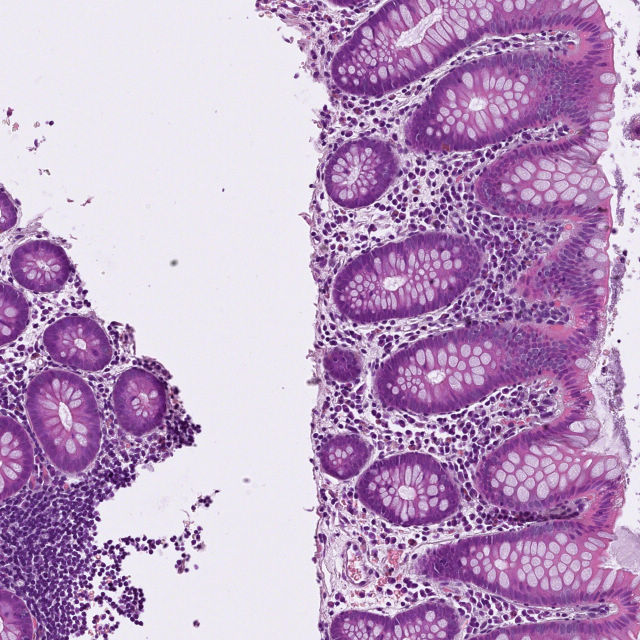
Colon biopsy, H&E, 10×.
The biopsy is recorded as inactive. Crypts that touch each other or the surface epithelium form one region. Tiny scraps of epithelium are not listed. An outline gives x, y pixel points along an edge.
Epithelium:
(391, 0) (356, 29) (332, 61) (333, 80) (347, 93) (378, 97) (399, 90) (484, 37) (570, 32) (577, 41) (561, 52) (514, 51) (455, 68) (405, 128) (409, 146) (422, 153) (471, 151) (555, 122) (574, 128) (573, 136) (508, 152) (476, 185) (479, 200) (491, 211) (566, 223) (565, 238) (529, 270) (520, 286) (528, 299) (562, 300) (572, 312) (571, 324) (544, 328) (483, 323) (436, 334) (395, 353) (379, 371) (375, 389) (385, 405) (433, 416) (469, 406) (501, 387) (550, 381) (561, 394) (558, 416) (493, 451) (478, 470) (478, 486) (495, 505) (522, 513) (588, 497) (589, 506) (579, 517) (557, 516) (429, 550) (416, 571) (429, 580) (475, 584) (537, 607) (609, 603) (615, 608) (599, 620) (505, 626) (469, 639) (638, 639) (639, 577) (608, 565) (627, 469) (618, 455) (593, 450) (603, 435) (589, 380) (605, 334) (613, 266) (607, 252) (614, 227) (613, 194) (598, 160) (607, 148) (615, 88) (621, 82) (614, 35) (598, 0); excluding (442, 10) (440, 19) (434, 22) (426, 29) (421, 40) (418, 43) (415, 43) (409, 46) (397, 45) (397, 41) (402, 33) (409, 31) (417, 26) (423, 19) (432, 15) (436, 9)
(0, 186) (0, 234) (10, 230) (16, 224) (19, 217) (19, 207) (9, 193)
(20, 246) (10, 262) (18, 283) (38, 294) (59, 291) (67, 283) (74, 268) (63, 248) (47, 240) (33, 240)
(377, 138) (354, 139) (330, 157) (324, 173) (325, 189) (338, 205) (350, 210) (369, 206) (393, 184) (399, 162) (388, 144)
(482, 254) (465, 237) (418, 233) (351, 261) (336, 279) (333, 301) (364, 325) (415, 318) (459, 297) (478, 277)
(4, 283) (0, 283) (0, 347) (19, 337) (30, 320) (24, 297)
(49, 370) (30, 384) (26, 408) (54, 464) (75, 473) (86, 468) (99, 450) (102, 418) (85, 381) (70, 372)
(45, 332) (44, 345) (61, 364) (95, 372) (106, 366) (111, 359) (112, 348) (105, 331) (86, 315) (67, 316)
(125, 371) (115, 385) (114, 411) (123, 428) (140, 436) (163, 422) (169, 399) (167, 388) (160, 378) (141, 368)
(330, 351) (323, 360) (323, 366) (328, 374) (342, 382) (352, 381) (360, 375) (363, 364) (357, 354) (341, 348)
(7, 417) (0, 417) (0, 500) (17, 492) (34, 468) (31, 441) (22, 426)
(348, 433) (327, 438) (319, 453) (319, 461) (323, 470) (343, 482) (357, 475) (371, 455) (365, 441)
(357, 485) (361, 501) (393, 525) (417, 528) (437, 524) (459, 505) (460, 494) (448, 472) (424, 453) (407, 452) (376, 461)
(0, 589) (0, 639) (33, 639) (34, 627) (25, 605) (15, 595)
(461, 625) (451, 606) (426, 602) (394, 616) (348, 610) (332, 622) (331, 639) (456, 639)
Epithelium makes up about 50% of the tissue, in 15 regions, 6 cut by the border.